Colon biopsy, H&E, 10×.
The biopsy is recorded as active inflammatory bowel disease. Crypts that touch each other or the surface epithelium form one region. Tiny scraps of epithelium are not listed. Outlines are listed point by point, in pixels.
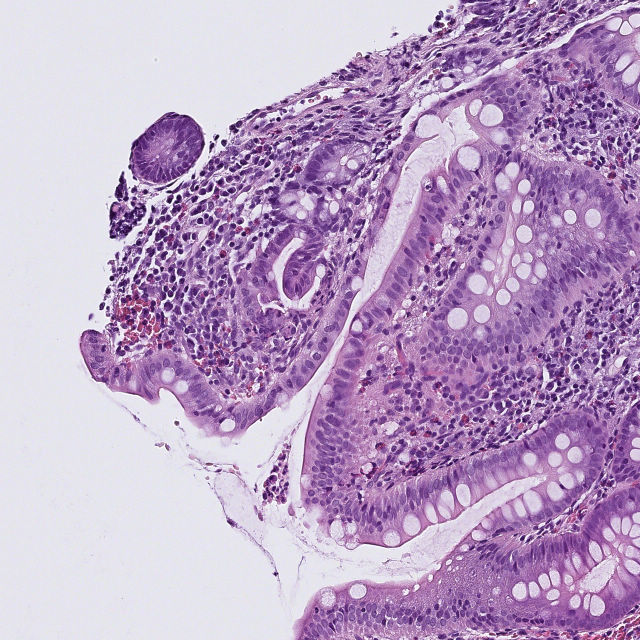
Epithelium:
482,46 444,57 439,71 451,82 447,94 421,113 389,154 366,235 325,324 307,336 306,351 266,395 230,403 173,354 118,361 102,333 90,329 80,339 97,382 152,402 161,389 168,391 195,426 231,439 289,403 342,338 311,410 299,487 306,513 319,513 316,522 328,536 338,524 345,544 397,548 512,482 539,480 493,509 419,581 356,580 316,595 297,622 295,639 424,636 521,624 593,632 610,629 639,602 639,402 616,438 612,471 623,487 576,532 529,545 512,540 561,514 600,473 606,433 581,412 421,480 380,492 358,488 367,440 357,395 361,373 445,226 482,178 488,182 490,218 438,311 406,343 425,372 477,381 490,364 524,356 565,305 605,284 639,253 639,222 598,175 523,149 538,97 524,81 499,71 499,59; excluding 615,563 612,574 600,589 591,591 582,586 593,569 603,561 613,561; excluding 463,106 466,120 477,138 466,142 446,162 425,176 399,246 379,286 350,316 352,303 360,292 355,287 355,282 363,281 366,277 371,253 387,221 405,164 414,151 427,141 420,134 420,119 437,118 445,121 452,111
185,115 167,114 133,144 131,165 141,178 159,185 170,183 195,165 206,143 200,127
612,12 579,30 561,48 561,54 598,66 608,89 639,109 639,7
360,133 320,145 304,175 271,197 274,216 284,227 259,249 251,270 238,281 244,312 251,319 273,324 282,318 272,307 281,293 299,301 316,277 322,287 332,282 335,270 325,255 331,232 340,219 366,207 351,188 373,164 376,150; excluding 301,239 302,240 301,245 289,256 284,264 282,272 282,287 279,288 274,273 274,264 279,258 283,250 294,239
Epithelium makes up about 50% of the tissue, in 4 regions, 2 cut by the border.